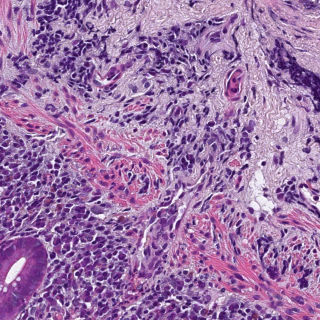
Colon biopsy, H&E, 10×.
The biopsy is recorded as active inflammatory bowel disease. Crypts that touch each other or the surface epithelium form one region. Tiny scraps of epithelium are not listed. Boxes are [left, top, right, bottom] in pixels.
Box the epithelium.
[0, 237, 48, 319]
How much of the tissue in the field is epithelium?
Under 5%.